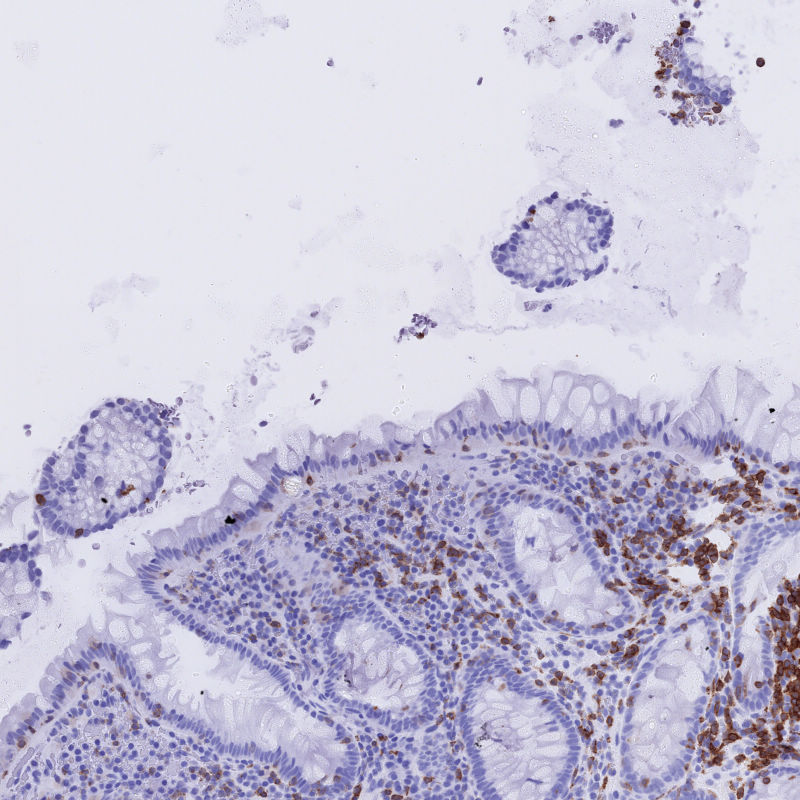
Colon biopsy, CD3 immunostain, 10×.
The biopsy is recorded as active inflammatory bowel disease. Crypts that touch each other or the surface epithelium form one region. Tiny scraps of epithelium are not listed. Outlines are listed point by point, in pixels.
Epithelium:
681,34 670,50 676,62 676,76 681,86 700,106 716,111 723,110 733,102 736,94 731,78 726,75 720,76 716,72 709,73 699,53 688,51 689,46 703,47 703,41 690,33
607,209 581,199 564,201 558,193 538,201 494,250 496,269 541,290 566,288 599,275 607,258 594,266 589,260 606,250 614,235 614,218
799,386 793,383 792,395 780,407 768,403 750,425 754,410 772,394 763,380 738,365 730,414 715,377 705,383 694,405 680,412 675,400 646,405 640,396 618,392 597,374 559,369 548,381 538,374 506,379 503,384 513,393 505,414 483,390 417,431 392,420 373,435 345,431 333,436 311,429 284,453 274,447 249,458 245,465 253,480 236,475 217,505 159,529 146,539 144,549 127,554 125,570 111,571 117,582 107,596 133,605 133,612 105,605 102,627 89,622 80,628 75,641 47,666 38,692 26,695 2,718 0,787 42,728 95,673 107,668 150,718 219,756 261,765 311,799 344,795 356,783 362,760 349,729 308,701 282,665 172,599 166,584 177,571 258,530 293,491 363,478 388,466 516,444 577,460 653,446 701,464 718,465 731,456 799,476 799,454 791,448 799,435; excluding 171,625 179,626 200,639 208,657 218,654 218,663 214,671 220,674 223,680 225,679 231,684 238,678 252,682 248,687 251,692 250,695 243,696 240,694 237,698 233,697 231,699 232,718 230,720 226,716 225,696 223,694 214,698 211,694 205,692 201,700 197,702 196,707 193,708 194,695 188,696 185,702 181,702 180,695 182,691 179,689 172,694 171,689 174,686 169,679 164,686 156,683 156,680 161,675 169,675 175,665 176,654 173,652 166,654 162,638 171,633
148,403 120,398 96,405 72,440 43,463 32,519 50,539 38,533 30,542 0,550 0,593 19,608 0,615 0,651 22,635 24,623 50,598 42,588 38,559 47,556 57,566 69,540 111,531 137,517 165,486 174,439 159,411
475,496 485,539 542,622 557,631 598,635 634,621 629,592 577,511 513,485 488,485; excluding 590,569 590,573 581,581 585,587 582,593 563,595 559,592 548,603 541,600 542,590 557,585 555,570 567,558 571,558 579,568 586,566
306,577 303,598 318,626 326,698 396,733 428,725 441,704 430,656 348,581
712,617 698,614 674,626 633,681 619,744 620,775 633,792 661,795 693,762 721,652; excluding 679,652 686,655 697,665 701,673 702,684 700,693 694,700 683,701 676,696 673,699 674,705 671,706 667,701 668,692 666,689 653,690 648,688 646,684 648,677 651,675 656,680 668,682 675,687 683,674 683,670 669,663 667,658 669,655
799,521 753,524 747,532 735,562 731,585 734,603 732,685 734,697 749,711 759,711 773,704 776,683 773,661 773,611 769,610 765,615 759,614 756,617 754,627 759,649 753,650 746,646 748,635 744,631 748,616 767,598 764,593 758,592 746,603 743,597 747,591 747,582 760,566 761,560 773,557 788,540 799,535
480,653 464,671 457,714 484,799 559,799 580,763 574,722 507,657
799,767 776,766 758,773 746,785 744,799 768,799 775,786 784,795 784,799 799,799
Epithelium makes up about 50% of the tissue, in 10 regions, 5 cut by the border.